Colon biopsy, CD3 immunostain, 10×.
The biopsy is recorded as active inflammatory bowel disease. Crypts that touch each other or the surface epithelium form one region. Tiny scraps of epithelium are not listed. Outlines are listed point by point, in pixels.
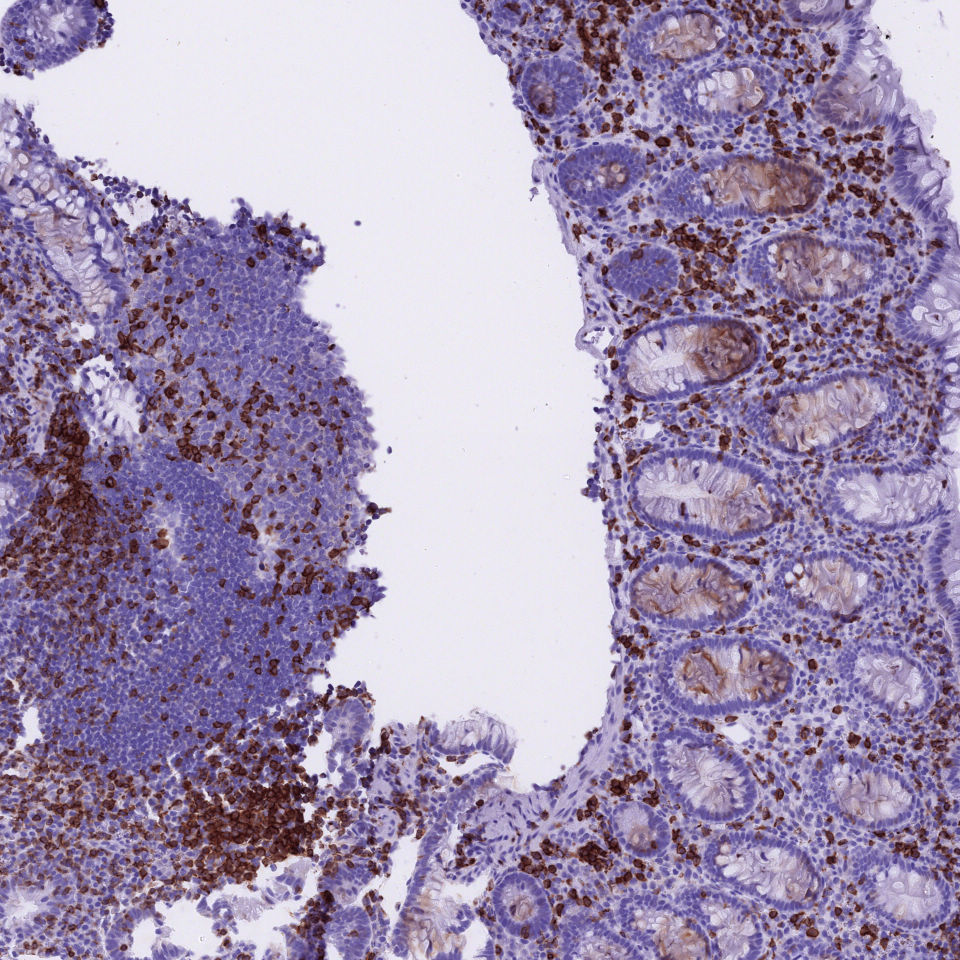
Epithelium:
(4, 100) (0, 206) (32, 240) (82, 317) (93, 326) (111, 323) (132, 297) (121, 238) (85, 181) (24, 141) (28, 121) (16, 104)
(0, 25) (2, 43) (12, 57) (39, 69) (56, 67) (87, 47) (96, 26) (96, 3) (19, 0)
(571, 61) (560, 58) (537, 60) (524, 70) (521, 80) (524, 97) (544, 119) (569, 114) (585, 96) (586, 76)
(730, 35) (724, 23) (705, 9) (675, 8) (641, 19) (627, 33) (623, 49) (636, 63) (664, 71) (709, 58) (721, 50)
(777, 80) (771, 70) (754, 62) (716, 64) (677, 78) (662, 98) (677, 118) (721, 125) (763, 111) (775, 95)
(782, 0) (797, 24) (840, 31) (842, 49) (814, 109) (840, 130) (871, 130) (888, 140) (888, 182) (927, 234) (924, 270) (892, 314) (895, 334) (933, 360) (927, 436) (906, 462) (830, 471) (823, 499) (842, 520) (877, 533) (933, 527) (927, 576) (950, 629) (959, 671) (959, 454) (947, 442) (959, 424) (959, 226) (948, 211) (953, 194) (939, 155) (925, 141) (920, 110) (904, 94) (901, 76) (871, 20) (874, 0)
(639, 150) (620, 143) (606, 143) (574, 152) (558, 169) (559, 185) (567, 196) (584, 205) (599, 207) (613, 203) (645, 174) (645, 162)
(678, 260) (674, 254) (658, 246) (625, 250) (610, 262) (609, 279) (625, 295) (634, 299) (647, 299) (676, 284) (679, 277)
(823, 180) (812, 167) (777, 155) (710, 154) (668, 180) (656, 194) (656, 212) (679, 220) (782, 218) (809, 210)
(744, 268) (753, 286) (798, 304) (850, 299) (876, 287) (886, 274) (882, 256) (871, 244) (825, 240) (804, 232) (764, 240) (751, 251)
(85, 369) (80, 374) (78, 391) (90, 422) (115, 444) (136, 443) (139, 437) (130, 422) (121, 415) (118, 405) (126, 403) (133, 407) (140, 403) (142, 398) (132, 383) (119, 379) (105, 368)
(761, 341) (734, 318) (676, 317) (632, 332) (616, 351) (611, 371) (637, 401) (678, 400) (726, 385) (756, 367)
(902, 394) (898, 384) (886, 375) (848, 369) (812, 382) (788, 384) (761, 395) (742, 397) (729, 405) (728, 412) (768, 447) (790, 456) (806, 457) (836, 448) (888, 422) (897, 413)
(14, 472) (0, 473) (0, 538) (5, 537) (15, 527) (16, 519) (29, 508) (35, 498) (31, 481)
(631, 471) (630, 504) (660, 530) (738, 542) (769, 531) (783, 518) (783, 493) (771, 478) (723, 453) (669, 449) (642, 460)
(629, 586) (636, 611) (681, 630) (734, 622) (749, 611) (754, 599) (750, 580) (718, 560) (696, 555) (658, 556) (636, 573)
(656, 661) (656, 689) (694, 716) (731, 716) (770, 706) (794, 684) (787, 656) (763, 639) (699, 637) (669, 648)
(772, 582) (772, 594) (781, 604) (832, 620) (854, 618) (878, 605) (888, 593) (877, 570) (833, 549) (785, 561)
(836, 658) (834, 668) (849, 688) (894, 717) (911, 718) (922, 714) (934, 700) (935, 684) (931, 676) (896, 647) (856, 639) (848, 643)
(355, 699) (342, 699) (323, 715) (324, 725) (333, 738) (325, 755) (326, 769) (331, 774) (336, 772) (341, 779) (332, 791) (337, 799) (345, 799) (359, 789) (356, 774) (348, 762) (351, 755) (361, 749) (372, 726) (366, 707)
(517, 747) (516, 739) (509, 735) (505, 724) (488, 714) (480, 713) (452, 721) (441, 730) (432, 720) (423, 722) (428, 743) (446, 757) (482, 754) (508, 765)
(656, 735) (651, 748) (656, 776) (684, 812) (723, 823) (753, 807) (757, 786) (751, 770) (727, 744) (683, 728)
(814, 762) (807, 777) (808, 789) (844, 823) (864, 830) (882, 830) (897, 826) (912, 815) (917, 802) (915, 790) (906, 777) (895, 770) (844, 751) (825, 752)
(959, 737) (944, 765) (946, 781) (951, 791) (959, 798)
(67, 876) (39, 863) (0, 884) (1, 932) (12, 939) (26, 939) (53, 926) (73, 893)
(309, 866) (304, 861) (295, 861) (285, 867) (275, 877) (273, 889) (268, 886) (264, 890) (258, 888) (261, 895) (257, 899) (238, 897) (233, 893) (224, 894) (210, 908) (206, 902) (207, 896) (203, 895) (197, 905) (197, 910) (202, 916) (214, 920) (211, 930) (217, 937) (224, 936) (228, 932) (228, 927) (236, 933) (235, 919) (237, 917) (248, 921) (252, 918) (257, 919) (258, 911) (272, 909) (278, 901) (298, 900) (304, 889)
(346, 860) (323, 872) (318, 895) (324, 909) (324, 931) (341, 959) (361, 959) (371, 928) (366, 911) (352, 901) (373, 879) (375, 869) (370, 862)
(499, 771) (488, 770) (452, 793) (420, 843) (412, 879) (392, 932) (392, 951) (398, 958) (419, 959) (420, 954) (426, 959) (468, 959) (463, 957) (467, 944) (464, 933) (475, 914) (467, 903) (441, 895) (451, 872) (450, 837) (464, 810) (500, 789)
(508, 874) (492, 892) (495, 913) (512, 934) (524, 938) (536, 937) (547, 928) (551, 918) (544, 892) (529, 876) (518, 872)
(618, 804) (610, 816) (611, 828) (617, 840) (639, 857) (651, 858) (661, 855) (667, 848) (671, 836) (669, 825) (664, 818) (647, 805) (635, 800)
(618, 907) (622, 927) (656, 959) (757, 959) (763, 946) (754, 910) (705, 886) (688, 887) (673, 901) (636, 893)
(707, 844) (705, 867) (724, 884) (783, 913) (816, 903) (820, 875) (808, 853) (792, 842) (751, 830) (726, 832)
(851, 854) (846, 874) (879, 918) (898, 928) (924, 930) (949, 914) (951, 891) (934, 870) (877, 849) (859, 848)
(105, 939) (106, 949) (112, 959) (181, 959) (191, 954) (181, 945) (158, 939) (151, 945) (149, 956) (134, 955) (132, 947) (135, 929) (144, 920) (163, 922) (164, 917) (151, 904) (133, 907) (117, 918)
(261, 959) (318, 959) (314, 952) (289, 928) (285, 927) (281, 931) (285, 938) (287, 956) (284, 958) (276, 951) (270, 951) (267, 952)
(561, 926) (562, 959) (647, 959) (636, 947) (592, 914) (573, 914)
(779, 954) (779, 959) (846, 959) (833, 945) (798, 937) (786, 941)
Epithelium makes up about 35% of the tissue, in 37 regions, 13 cut by the border.